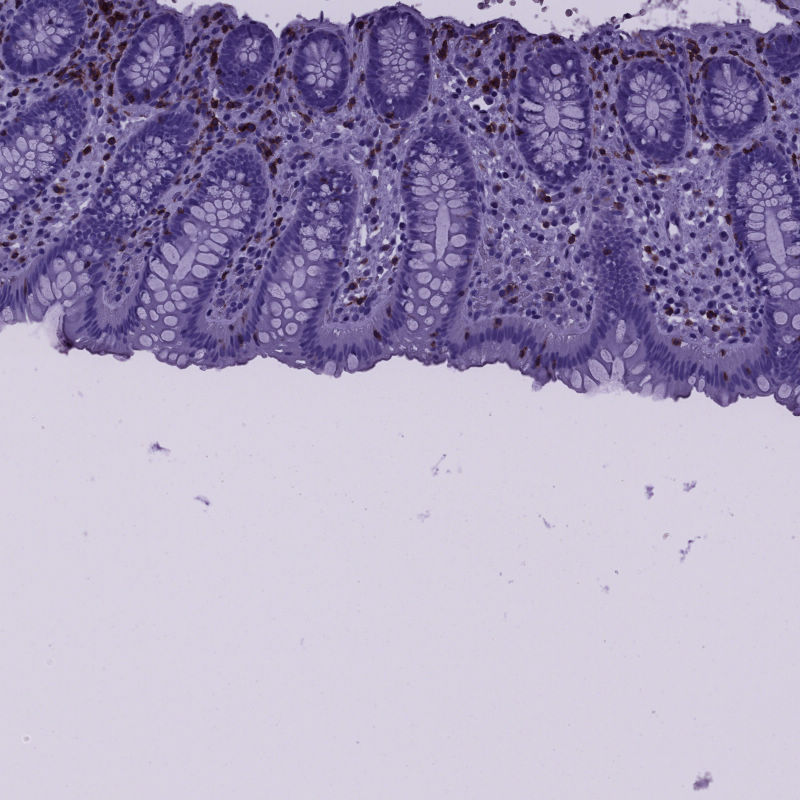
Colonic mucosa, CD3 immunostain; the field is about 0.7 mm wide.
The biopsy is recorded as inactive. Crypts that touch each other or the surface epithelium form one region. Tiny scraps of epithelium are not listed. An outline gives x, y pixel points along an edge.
Epithelium makes up about 55% of the tissue, in 11 regions, 4 cut by the border.
Epithelium:
0,276 0,330 41,323 56,311 65,347 121,360 145,351 170,366 208,370 268,356 331,377 365,372 396,356 459,371 499,363 539,385 558,381 580,394 610,384 655,399 679,400 698,391 721,407 771,396 799,415 799,190 788,161 768,144 754,144 730,160 724,179 726,219 764,297 764,333 754,344 720,353 683,346 659,329 635,231 606,208 595,215 574,257 595,293 586,327 564,334 522,318 467,324 463,307 479,243 482,188 467,141 450,126 427,128 411,143 400,175 406,235 394,285 368,319 343,332 326,322 361,187 355,162 339,157 321,160 308,176 252,303 235,322 212,320 208,304 268,201 264,166 246,148 210,162 163,230 131,296 115,308 104,303 118,249 177,184 190,159 198,124 185,111 160,113 140,126 62,238 24,272
77,88 35,102 0,132 0,229 71,160 87,126 86,102
80,0 31,1 15,18 2,45 9,68 34,76 59,64 79,42 86,11
172,12 163,12 141,27 118,67 118,90 131,104 146,104 159,98 175,80 185,29
256,21 236,27 220,52 216,81 223,92 233,97 253,90 270,69 275,55 274,35
339,26 335,32 318,30 308,35 294,55 295,86 304,103 316,110 340,107 350,80 351,57
389,7 376,16 369,29 365,84 380,113 392,119 406,119 420,110 432,87 429,40 416,14 409,9
566,47 538,52 518,78 516,141 529,169 548,186 563,186 579,176 591,144 585,65 579,53
637,61 621,76 617,116 643,156 666,164 676,160 687,144 685,100 679,81 668,67 652,60
720,56 702,70 703,114 715,134 728,142 739,142 761,123 766,97 749,68 735,58
773,33 769,36 764,48 764,55 769,66 779,76 798,73 799,36 784,31